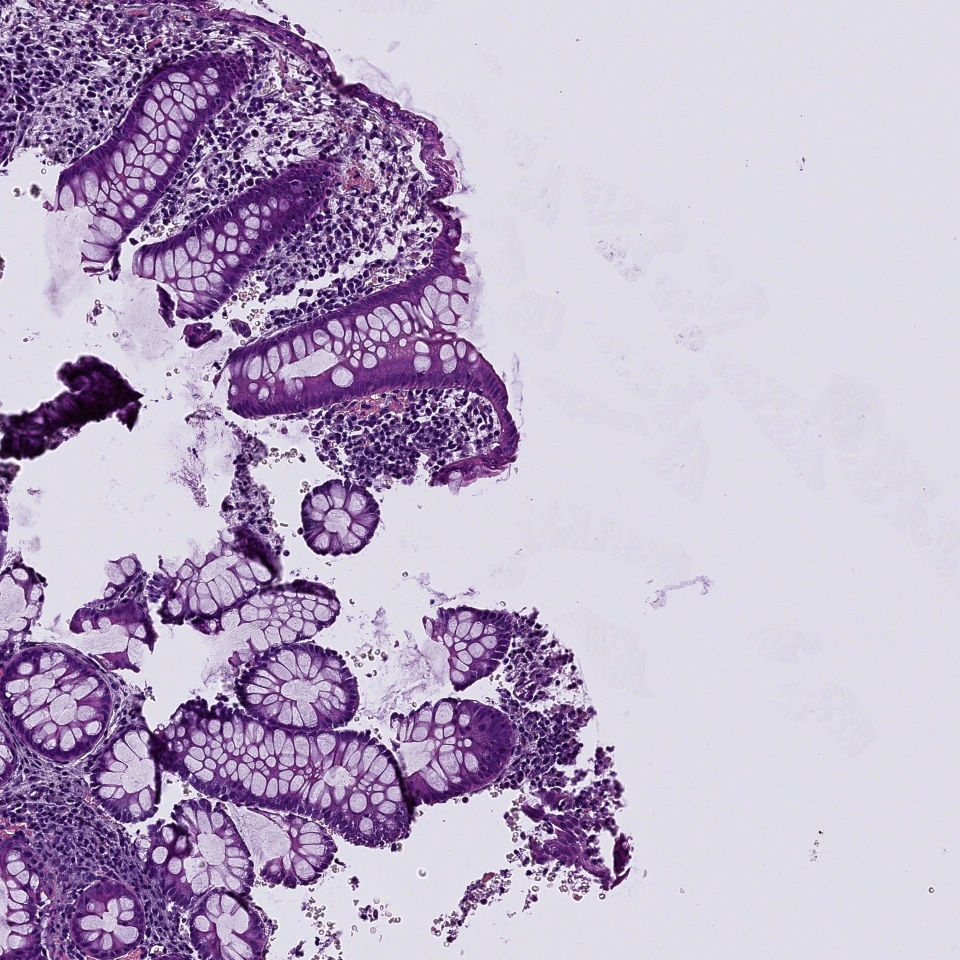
Colon biopsy, H&E, 10×.
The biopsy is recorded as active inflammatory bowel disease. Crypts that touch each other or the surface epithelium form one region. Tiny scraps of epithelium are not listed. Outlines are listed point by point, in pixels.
Epithelium:
242,52 189,57 156,68 109,140 60,175 54,201 42,207 54,214 84,205 92,213 91,229 98,236 90,243 94,254 82,254 83,270 92,278 118,279 122,244 152,212 202,127 247,78
107,0 144,7 175,4 216,23 265,33 311,66 337,93 365,102 420,136 419,158 433,178 432,188 421,199 439,217 442,228 432,245 429,265 405,282 234,351 223,366 229,375 229,408 243,418 258,419 306,412 390,390 465,388 493,406 500,433 493,449 438,474 440,482 467,486 511,462 520,435 508,408 507,388 476,347 448,328 429,296 434,291 449,299 464,299 467,295 461,286 470,284 458,249 462,225 442,202 454,192 458,172 447,158 443,134 436,124 403,110 362,83 347,84 326,49 292,32 283,20 276,24 235,7 226,8 217,0
328,165 317,158 302,161 135,254 137,274 159,282 158,312 171,324 176,317 189,322 183,334 191,348 222,336 203,319 220,309 259,258 299,231 319,207 332,175
0,503 0,585 7,576 24,592 32,593 40,591 42,586 37,573 33,569 20,562 15,562 11,568 7,569 3,573 1,572 8,545 7,532 10,520 7,512
350,480 330,480 316,487 302,503 303,536 309,548 323,557 361,552 380,522 380,508 373,496
136,557 130,555 114,563 120,579 109,582 102,590 102,596 93,601 96,608 85,607 75,613 70,622 70,629 74,633 81,635 88,630 97,631 108,625 121,629 128,640 137,641 150,648 157,638 151,618 140,605 135,602 122,602 110,608 99,607 100,604 116,599 139,576 142,567
241,527 221,542 235,557 227,569 237,583 232,599 211,593 214,608 205,608 201,569 193,565 186,576 160,580 159,613 167,623 215,635 229,614 254,608 279,624 280,641 265,649 250,645 245,659 233,656 242,670 235,686 240,709 190,702 162,728 134,723 97,756 91,794 118,821 141,823 158,812 167,772 253,812 283,812 289,850 261,874 294,888 315,883 332,863 337,847 330,831 358,846 380,847 399,838 420,805 489,783 509,761 515,733 503,713 470,699 448,697 394,714 408,742 433,746 426,765 408,773 369,731 344,730 359,707 358,683 341,655 308,641 336,621 338,597 316,582 283,583 270,548; excluding 131,737 136,737 146,747 147,754 154,763 153,783 135,791 129,791 120,783 106,780 114,772 113,766 122,762 117,755 117,747 127,746; excluding 290,681 304,680 328,685 328,688 321,691 310,703 314,716 312,721 308,722 303,718 297,723 292,718 287,721 283,719 286,708 295,708 297,705 284,694 284,686
504,610 461,605 437,613 429,633 448,650 448,678 455,689 464,690 488,677 505,657 513,623
0,723 0,788 13,775 19,761 17,748
40,644 19,654 2,673 0,704 32,749 57,761 72,760 90,751 107,730 112,693 91,665 53,644
0,838 0,881 10,902 5,915 7,945 0,948 0,959 48,959 38,918 39,904 49,889 47,869 16,838
104,882 81,897 71,921 71,933 79,947 92,957 115,959 143,941 146,917 132,890 121,883
183,801 170,822 160,820 149,827 144,868 165,897 183,907 195,906 188,920 190,940 203,959 265,959 266,933 251,893 256,867 250,849 219,804; excluding 202,816 212,834 223,844 224,873 219,887 209,886 197,889 188,877 186,861 193,855 195,846 204,832 201,827
536,791 533,795 542,803 534,808 524,805 521,809 532,821 543,824 542,829 549,838 542,843 535,837 529,838 532,861 540,865 558,862 582,868 598,879 603,891 612,890 621,884 630,872 627,863 634,851 632,836 621,833 615,838 613,867 610,869 603,858 598,856 599,840 595,835 588,834 595,823 583,813 582,801 547,786
Epithelium makes up about 45% of the tissue, in 14 regions, 7 cut by the border.